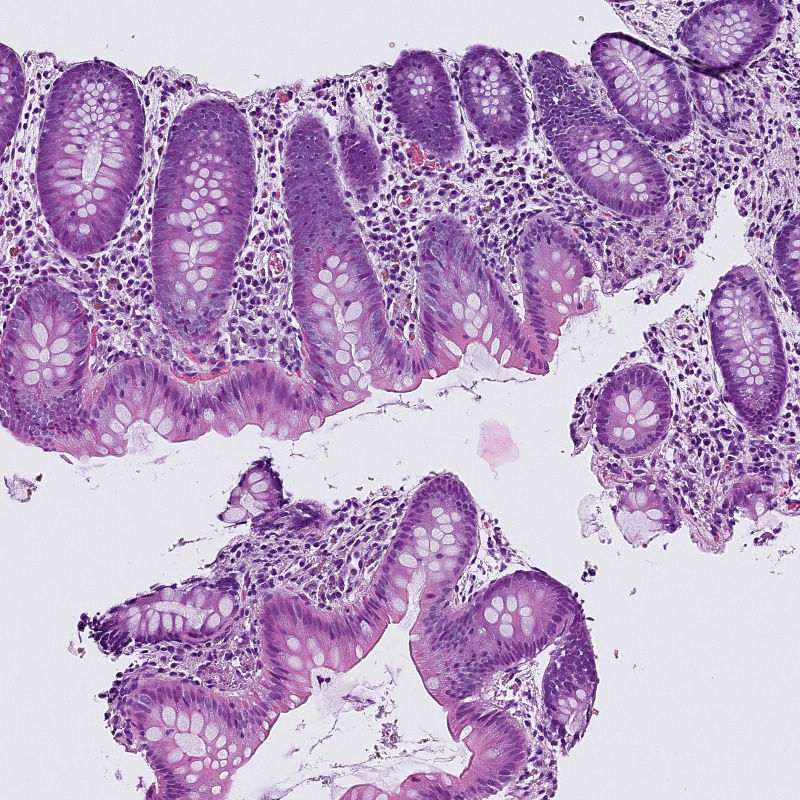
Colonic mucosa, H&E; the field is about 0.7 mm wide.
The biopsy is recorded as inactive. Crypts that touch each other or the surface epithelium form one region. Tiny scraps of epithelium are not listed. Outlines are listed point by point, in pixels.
Epithelium:
594,268 557,222 545,216 532,221 520,240 521,319 452,217 438,217 420,238 421,343 406,345 386,321 381,285 339,188 328,132 308,114 291,131 283,171 292,300 307,380 251,363 210,385 188,387 151,359 139,358 90,389 86,310 76,294 40,280 17,300 0,344 0,422 25,444 78,459 122,457 125,434 137,422 175,443 211,430 227,436 247,425 272,426 274,436 285,431 292,440 313,431 314,421 322,425 363,402 369,386 403,394 446,374 470,344 480,344 509,368 532,375 548,371 561,327 599,307 596,291 581,287
1,42 0,169 2,157 17,131 27,97 27,80 15,52
98,60 55,82 37,148 45,219 77,257 101,250 120,230 145,159 147,120 135,86
222,99 197,102 175,119 153,209 156,306 196,359 227,313 258,190 248,123
351,121 339,136 340,157 348,185 360,201 368,203 380,189 385,168 373,140
406,51 387,73 391,109 410,138 450,159 464,141 450,79 432,54
476,46 461,63 464,106 479,135 490,145 507,149 526,135 528,105 507,61 492,48
540,53 531,70 540,125 572,181 614,211 657,218 671,193 662,164 581,91 562,57
602,35 590,58 619,114 652,139 682,140 690,132 692,112 673,60 623,32
775,0 718,0 695,13 682,29 692,94 704,120 716,129 726,129 730,118 722,76 742,68 775,35 781,20
798,215 793,218 778,235 774,246 774,259 778,268 779,281 783,290 789,298 799,321
644,365 615,376 603,389 595,407 598,441 611,452 628,457 654,449 664,438 671,420 672,395 668,385 657,372
743,266 726,275 713,292 709,333 729,400 748,429 760,433 780,414 789,371 767,292 754,271
588,627 570,589 541,570 509,574 466,608 455,609 454,587 476,546 479,515 462,482 448,474 436,477 411,499 360,599 331,613 289,595 263,605 264,667 250,691 225,696 177,679 154,679 133,695 138,749 156,778 145,799 226,799 232,776 280,715 309,698 313,671 348,671 390,624 406,616 410,585 419,572 425,577 410,631 411,654 426,690 446,713 450,734 471,753 469,764 457,776 413,773 393,792 359,784 340,799 486,799 515,779 529,748 519,722 485,698 491,681 557,641 542,700 552,729 569,749 592,717 599,681
216,516 228,529 248,525 264,534 268,531 315,534 329,526 332,514 316,501 293,502 284,497 278,473 269,462 259,460 242,475 229,493 225,508
618,489 616,510 643,513 660,530 668,533 678,529 681,522 678,508 660,486 651,481 635,481
772,478 754,474 739,479 726,495 724,505 732,515 740,513 756,519 772,510 775,505
240,585 233,576 194,577 159,586 108,615 83,615 81,625 90,629 98,645 116,655 136,646 204,640 237,616
Epithelium makes up about 55% of the tissue, in 18 regions, 5 cut by the border.